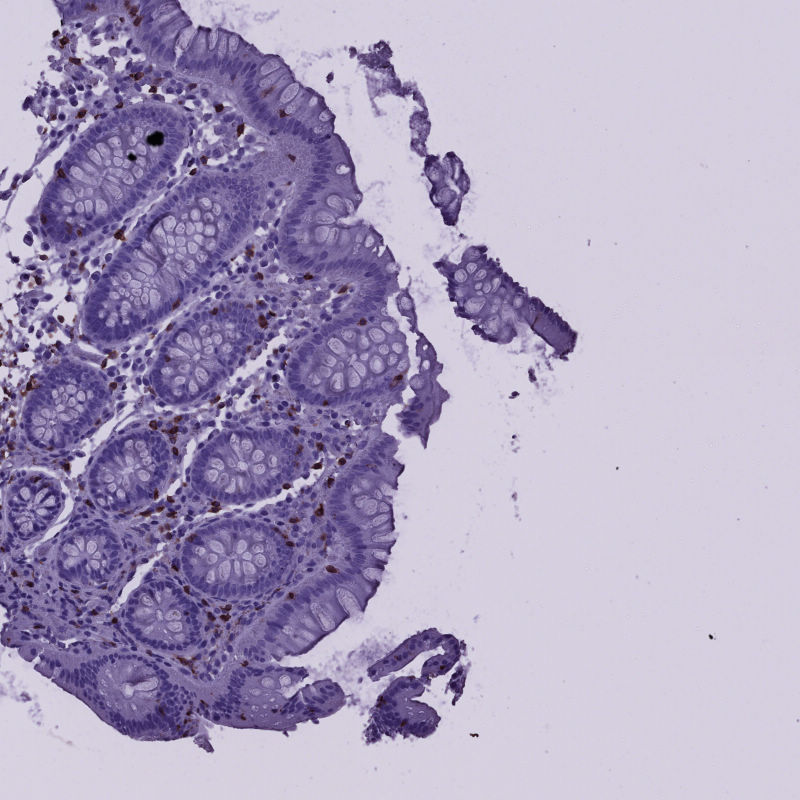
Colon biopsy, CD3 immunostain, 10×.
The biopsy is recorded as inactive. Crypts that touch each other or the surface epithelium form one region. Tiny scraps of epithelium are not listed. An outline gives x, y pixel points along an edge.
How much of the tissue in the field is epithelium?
About 55%.
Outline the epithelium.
(184, 116) (164, 104) (143, 103) (90, 125) (43, 190) (37, 211) (45, 237) (61, 246) (75, 244) (146, 201) (184, 149)
(51, 0) (67, 22) (126, 18) (149, 60) (222, 90) (290, 162) (294, 187) (278, 233) (280, 259) (294, 272) (355, 292) (295, 349) (287, 385) (311, 406) (399, 405) (401, 431) (427, 443) (450, 398) (437, 380) (443, 366) (418, 329) (393, 253) (374, 227) (355, 219) (362, 199) (356, 167) (324, 97) (276, 54) (226, 28) (195, 25) (178, 0)
(265, 178) (245, 166) (205, 172) (177, 187) (89, 288) (81, 310) (85, 336) (119, 344) (178, 310) (254, 231)
(429, 154) (423, 168) (423, 174) (431, 184) (429, 200) (440, 210) (444, 223) (454, 226) (463, 196) (470, 188) (469, 177) (462, 161) (453, 152) (446, 153) (441, 160) (438, 155)
(433, 264) (447, 281) (456, 316) (470, 321) (474, 334) (485, 341) (508, 344) (530, 330) (561, 359) (573, 350) (576, 333) (540, 299) (530, 296) (489, 256) (486, 246) (472, 245) (456, 261) (443, 258)
(92, 366) (64, 360) (37, 377) (22, 413) (22, 429) (33, 446) (47, 452) (65, 449) (95, 422) (108, 392)
(252, 304) (225, 300) (176, 326) (158, 348) (149, 374) (157, 394) (172, 405) (189, 405) (215, 392) (260, 334)
(397, 440) (377, 426) (327, 495) (341, 556) (246, 632) (216, 678) (196, 683) (138, 654) (56, 651) (6, 630) (1, 641) (132, 738) (193, 737) (204, 720) (236, 729) (285, 729) (334, 714) (345, 701) (341, 686) (318, 679) (287, 696) (309, 673) (281, 662) (307, 653) (363, 612) (381, 585) (395, 544) (392, 492) (403, 471)
(42, 473) (34, 472) (20, 479) (5, 495) (8, 525) (22, 543) (44, 535) (64, 506) (58, 484)
(162, 437) (142, 429) (110, 441) (87, 475) (93, 499) (107, 510) (123, 511) (156, 498) (171, 472) (172, 453)
(306, 448) (287, 431) (274, 427) (223, 430) (193, 459) (191, 483) (197, 492) (224, 505) (257, 502) (300, 476)
(64, 534) (55, 555) (59, 577) (84, 587) (99, 588) (117, 574) (123, 563) (123, 549) (113, 531) (87, 526)
(141, 584) (130, 594) (123, 609) (125, 626) (143, 646) (160, 653) (191, 653) (203, 638) (203, 623) (194, 603) (169, 580)
(286, 535) (246, 517) (210, 523) (184, 543) (182, 573) (192, 586) (219, 600) (266, 593) (284, 582) (295, 561)
(463, 641) (429, 628) (407, 638) (368, 668) (368, 674) (378, 681) (401, 670) (422, 652) (438, 647) (443, 649) (442, 653) (432, 655) (423, 662) (419, 677) (408, 675) (394, 679) (378, 697) (364, 731) (368, 744) (378, 742) (383, 736) (393, 738) (401, 734) (425, 738) (435, 731) (440, 716) (435, 709) (417, 698) (423, 694) (432, 678) (445, 674) (460, 659) (466, 649)
(460, 664) (455, 669) (455, 672) (451, 675) (446, 686) (447, 690) (450, 689) (454, 693) (454, 698) (456, 700) (459, 699) (463, 692) (467, 674) (467, 668)